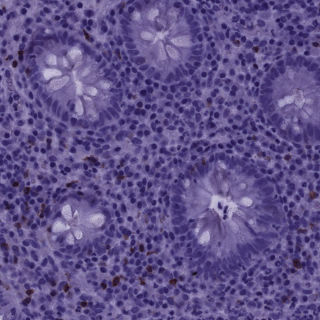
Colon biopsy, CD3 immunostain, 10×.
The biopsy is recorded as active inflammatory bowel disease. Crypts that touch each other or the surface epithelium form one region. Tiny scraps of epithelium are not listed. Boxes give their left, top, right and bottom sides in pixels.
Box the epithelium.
left=25, top=27, right=125, bottom=130
left=118, top=0, right=208, bottom=84
left=258, top=55, right=319, bottom=143
left=44, top=191, right=115, bottom=258
left=169, top=152, right=285, bottom=283
left=0, top=282, right=32, bottom=319
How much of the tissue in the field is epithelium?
About 35%.